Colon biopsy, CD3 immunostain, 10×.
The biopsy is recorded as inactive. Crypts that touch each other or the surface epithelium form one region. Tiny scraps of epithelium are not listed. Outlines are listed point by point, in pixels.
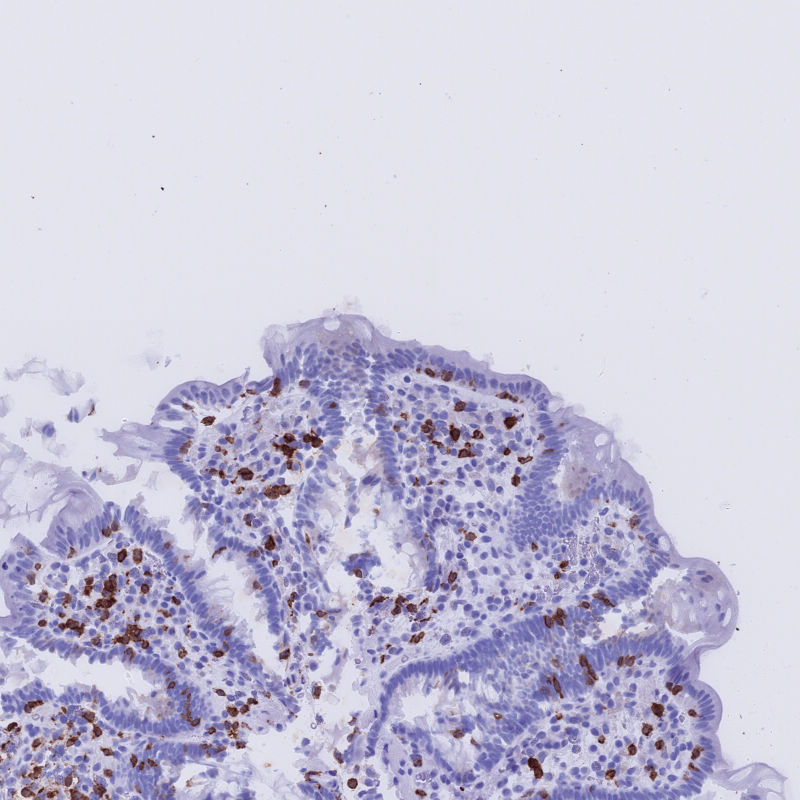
Epithelium:
(104, 436) (115, 446) (116, 457) (134, 461) (123, 482) (135, 480) (144, 462) (156, 462) (192, 491) (185, 497) (183, 520) (193, 524) (196, 541) (206, 534) (210, 561) (232, 562) (243, 572) (244, 590) (257, 600) (256, 619) (277, 638) (274, 649) (284, 651) (291, 635) (282, 625) (271, 572) (255, 547) (228, 532) (223, 512) (200, 497) (189, 459) (205, 415) (291, 387) (317, 406) (324, 442) (296, 497) (292, 526) (313, 596) (325, 613) (340, 617) (347, 602) (329, 585) (330, 566) (338, 563) (361, 580) (382, 566) (374, 548) (343, 556) (332, 539) (341, 514) (347, 529) (364, 497) (373, 497) (373, 525) (382, 522) (394, 550) (407, 556) (408, 589) (438, 588) (439, 550) (420, 510) (406, 501) (390, 406) (394, 382) (418, 374) (521, 407) (535, 432) (536, 452) (513, 498) (505, 543) (520, 554) (535, 555) (601, 510) (621, 509) (639, 541) (637, 560) (575, 605) (518, 620) (446, 655) (402, 667) (382, 685) (362, 756) (373, 757) (394, 739) (406, 741) (457, 786) (470, 786) (492, 773) (554, 705) (586, 696) (607, 672) (652, 662) (689, 719) (693, 748) (682, 776) (655, 788) (557, 785) (517, 799) (713, 799) (715, 791) (703, 791) (708, 780) (739, 799) (785, 798) (774, 787) (787, 781) (763, 761) (736, 767) (725, 755) (718, 734) (723, 704) (700, 678) (704, 657) (721, 648) (738, 625) (739, 600) (731, 582) (710, 559) (680, 553) (656, 516) (648, 481) (624, 456) (614, 431) (579, 414) (540, 379) (496, 371) (463, 349) (395, 339) (364, 315) (338, 313) (299, 320) (266, 335) (261, 349) (268, 375) (250, 379) (248, 369) (222, 383) (185, 381) (162, 399) (148, 423) (134, 422); excluding (438, 691) (436, 696) (437, 700) (431, 707) (431, 713) (433, 715) (433, 718) (430, 723) (428, 722) (428, 718) (430, 715) (428, 713) (418, 715) (411, 721) (408, 721) (405, 719) (405, 714) (402, 710) (404, 698) (407, 698) (417, 693) (427, 697) (434, 690); excluding (647, 601) (647, 606) (642, 615) (642, 620) (645, 624) (643, 631) (621, 632) (597, 642) (585, 642) (585, 640) (604, 621) (605, 616) (609, 613) (617, 613) (622, 606) (630, 607) (642, 600)
(26, 469) (27, 477) (48, 474) (34, 489) (33, 498) (41, 502) (38, 511) (55, 511) (40, 541) (35, 543) (18, 533) (0, 558) (0, 589) (8, 611) (0, 615) (0, 649) (5, 658) (13, 653) (16, 660) (0, 662) (0, 686) (12, 677) (25, 679) (27, 664) (38, 652) (47, 651) (74, 666) (83, 656) (90, 665) (118, 661) (128, 671) (138, 670) (152, 687) (146, 693) (129, 687) (125, 696) (113, 700) (96, 685) (81, 682) (64, 684) (57, 694) (37, 676) (0, 697) (0, 754) (3, 723) (48, 706) (86, 706) (121, 732) (160, 739) (132, 752) (120, 765) (129, 790) (143, 799) (256, 799) (250, 787) (257, 776) (254, 765) (246, 760) (228, 761) (228, 752) (220, 744) (176, 741) (216, 716) (215, 704) (201, 686) (169, 662) (126, 644) (101, 650) (57, 637) (44, 613) (46, 595) (33, 589) (40, 585) (50, 563) (67, 562) (125, 533) (178, 580) (198, 627) (259, 687) (296, 709) (298, 702) (280, 676) (254, 651) (248, 623) (232, 610) (231, 597) (217, 585) (220, 580) (208, 576) (207, 561) (177, 545) (168, 530) (170, 521) (149, 516) (143, 496) (122, 507) (104, 500) (69, 467) (40, 461)
(301, 737) (299, 744) (293, 750) (295, 753) (303, 755) (294, 762) (294, 767) (298, 769) (302, 780) (290, 784) (285, 791) (279, 794) (279, 798) (345, 799) (343, 781) (329, 769) (321, 757) (323, 751) (327, 751) (326, 745) (312, 737)
(368, 766) (365, 769) (365, 778) (369, 781) (369, 784) (363, 791) (360, 799) (385, 799) (382, 792) (378, 790) (380, 787) (378, 773) (372, 766)
Epithelium makes up about 50% of the tissue, in 4 regions, 4 cut by the border.